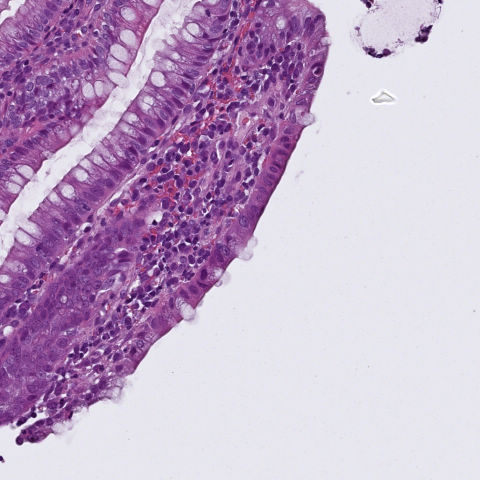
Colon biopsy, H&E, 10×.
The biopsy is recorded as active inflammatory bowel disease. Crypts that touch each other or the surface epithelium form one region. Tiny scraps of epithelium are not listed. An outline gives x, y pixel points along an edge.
Epithelium:
232,0 198,0 182,25 163,41 143,88 111,130 47,194 27,219 28,226 14,233 0,265 0,321 38,273 72,243 78,229 123,184 158,138 192,110 200,79 228,22
166,0 114,0 84,48 65,57 45,80 45,104 33,126 0,133 0,228 43,163 82,133 118,87 114,77 129,75
72,0 24,0 0,24 0,71 30,54
311,1 258,0 242,31 247,56 258,62 290,42 301,42 305,47 301,83 288,104 287,113 245,207 224,234 216,239 206,262 195,277 165,298 140,326 126,349 124,360 115,366 116,374 131,374 162,337 182,321 193,320 195,311 206,294 220,282 230,264 254,235 301,135 308,126 311,108 325,71 330,37 322,11
158,195 109,221 82,257 47,286 29,320 0,354 0,426 40,398 50,367 123,287 136,242 160,211
Epithelium makes up about 50% of the tissue, in 5 regions, 5 cut by the border.